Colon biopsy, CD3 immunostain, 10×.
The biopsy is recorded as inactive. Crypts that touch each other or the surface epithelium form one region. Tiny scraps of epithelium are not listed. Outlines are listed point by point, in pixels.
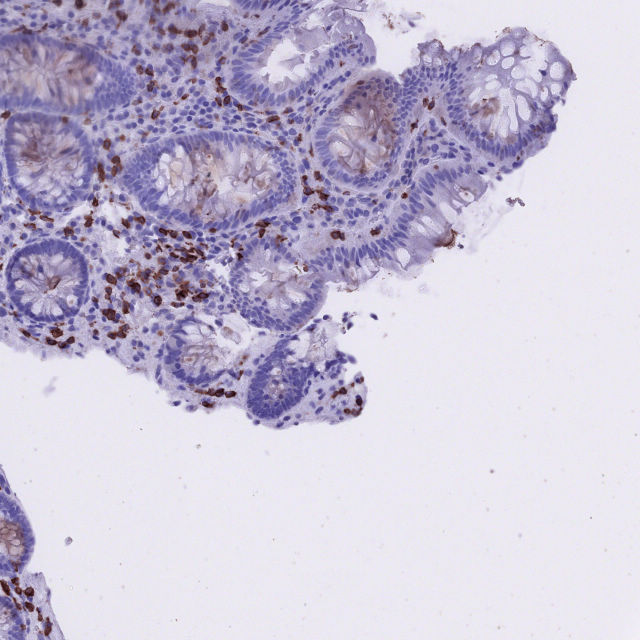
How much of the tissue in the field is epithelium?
About 55%.
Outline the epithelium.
0,35 0,110 24,112 9,117 4,129 7,173 0,159 0,200 7,178 34,210 70,211 87,196 99,165 95,142 67,117 126,105 139,82 86,44 31,29
227,0 237,15 267,22 230,63 229,85 251,106 295,105 343,68 375,63 376,46 358,16 363,0; excluding 288,40 297,49 297,53 284,56 279,64 290,71 293,77 290,78 287,76 282,81 271,81 268,75 263,75 261,73 261,70 267,66 269,57 277,46 282,44 285,40
572,65 547,41 538,77 516,76 526,70 536,41 526,31 509,32 489,46 447,49 436,39 422,42 412,66 396,76 365,76 321,120 313,138 317,161 341,184 377,188 393,175 425,114 488,159 524,160 554,131 554,107 574,80
47,239 26,245 7,264 6,288 28,319 59,323 77,314 86,303 89,263 68,242
120,169 120,184 143,209 208,233 286,209 299,193 288,153 259,137 229,131 167,138 139,150
477,166 442,159 422,167 384,223 365,231 326,227 304,236 295,249 277,236 251,239 230,272 234,308 193,311 182,318 166,344 168,372 190,386 210,384 244,354 220,347 217,332 237,345 252,327 282,333 283,339 260,356 246,402 262,421 288,413 304,398 311,381 345,354 334,338 343,324 330,315 318,316 330,284 358,287 382,270 406,273 452,246 454,225 445,211 459,215 486,191
0,492 0,576 9,576 29,563 35,536 18,501
0,594 0,639 26,639 27,628 18,604 11,596